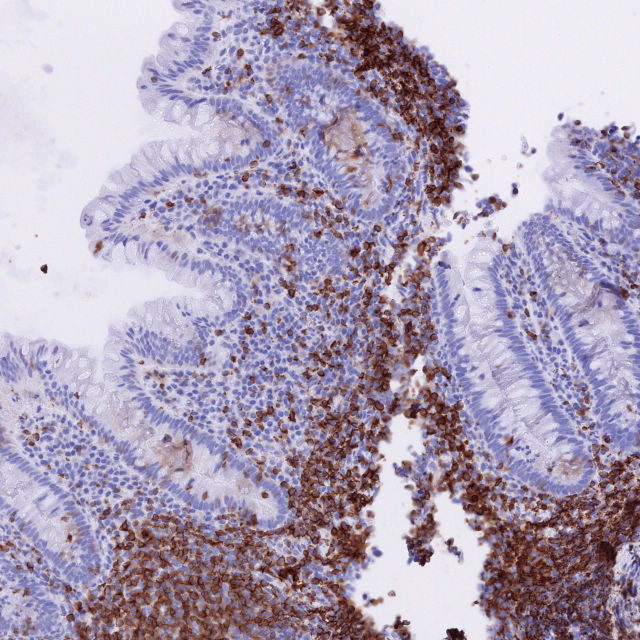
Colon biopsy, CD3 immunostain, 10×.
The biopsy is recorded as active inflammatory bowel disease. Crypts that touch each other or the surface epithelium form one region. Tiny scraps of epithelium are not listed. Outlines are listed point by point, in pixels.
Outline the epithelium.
(242, 0) (172, 1) (186, 21) (162, 34) (160, 51) (143, 61) (136, 86) (147, 113) (161, 111) (164, 121) (179, 126) (186, 117) (199, 134) (142, 146) (109, 176) (116, 189) (102, 187) (80, 218) (95, 258) (111, 262) (113, 249) (122, 245) (127, 264) (154, 266) (204, 297) (157, 298) (142, 311) (131, 308) (131, 321) (108, 332) (99, 381) (97, 358) (55, 340) (0, 335) (0, 511) (66, 579) (87, 589) (102, 566) (91, 521) (9, 433) (10, 413) (0, 395) (14, 395) (24, 383) (35, 382) (33, 398) (68, 412) (130, 468) (194, 509) (231, 514) (259, 531) (274, 531) (288, 514) (283, 493) (257, 466) (157, 405) (141, 380) (148, 365) (204, 368) (214, 335) (247, 302) (238, 273) (133, 221) (148, 197) (179, 180) (255, 166) (282, 144) (281, 133) (244, 103) (196, 97) (183, 87) (214, 55) (220, 12)
(272, 65) (270, 94) (344, 207) (367, 221) (388, 214) (407, 167) (397, 129) (341, 76) (302, 60)
(567, 123) (552, 134) (550, 150) (562, 166) (546, 179) (553, 197) (524, 224) (520, 238) (593, 389) (603, 437) (629, 451) (639, 446) (639, 320) (627, 292) (580, 253) (553, 218) (639, 254) (639, 211) (598, 165) (583, 130)
(199, 221) (203, 233) (273, 260) (304, 254) (315, 248) (323, 236) (301, 208) (273, 197) (238, 198) (205, 212)
(483, 232) (478, 238) (489, 243) (490, 258) (467, 264) (480, 275) (463, 278) (448, 251) (435, 265) (445, 340) (466, 403) (501, 470) (553, 497) (589, 492) (594, 461) (507, 298) (503, 281) (515, 262) (515, 240)
(0, 551) (0, 631) (56, 637) (60, 630) (57, 603)
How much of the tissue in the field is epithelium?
About 35%.